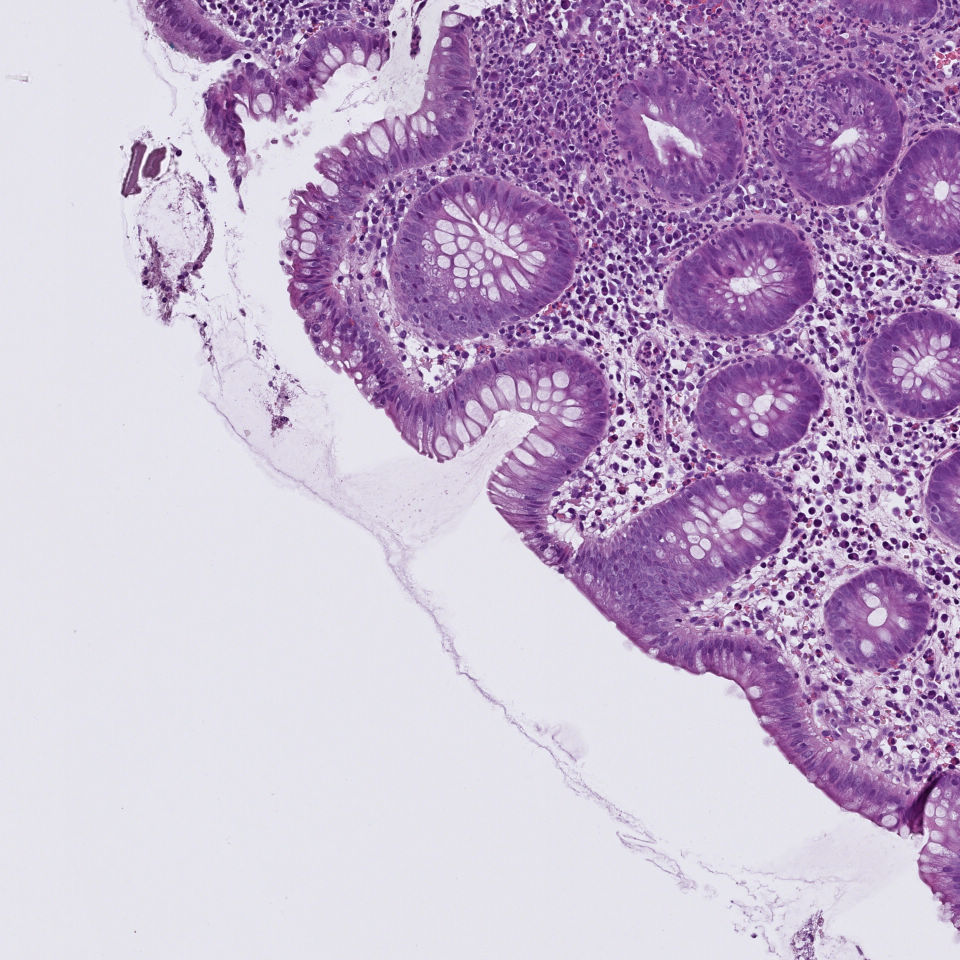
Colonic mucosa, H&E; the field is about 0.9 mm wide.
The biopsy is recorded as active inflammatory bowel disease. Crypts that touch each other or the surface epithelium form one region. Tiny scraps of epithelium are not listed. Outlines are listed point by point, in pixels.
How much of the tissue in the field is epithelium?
About 45%.
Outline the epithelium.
139,0 155,30 177,51 206,64 229,60 239,52 240,45 190,0
385,34 343,28 321,32 308,42 289,70 276,75 248,64 229,82 204,95 204,129 228,158 237,189 254,166 247,152 239,109 255,121 272,121 288,110 302,110 343,66 367,68 375,62 381,68 392,49
450,8 440,18 419,108 353,132 323,155 317,169 335,187 333,193 312,183 298,194 283,250 291,262 290,300 315,349 428,458 449,459 474,445 498,412 531,416 536,424 487,484 499,514 642,652 697,676 733,681 787,760 841,808 894,833 921,837 927,831 919,875 959,932 959,772 943,772 916,793 827,743 806,707 795,669 775,649 752,637 683,624 692,604 735,582 784,541 792,514 774,485 756,473 706,478 611,535 587,537 574,547 551,529 551,501 601,442 612,413 606,379 594,363 574,350 542,346 480,363 441,392 427,392 407,377 366,290 335,288 353,217 367,196 388,178 441,159 470,130 473,20
649,71 617,96 621,147 669,201 684,207 703,202 736,174 743,124 683,72; excluding 644,118 646,117 653,121 662,123 667,126 675,127 686,138 689,139 693,143 695,152 694,153 689,152 678,141 670,135 667,135 664,137 661,136 659,137 657,141 658,145 655,146 650,138 650,133 648,127 644,122
851,71 806,90 776,126 771,142 787,180 833,207 869,194 895,164 904,140 903,117 891,93
831,0 850,16 891,27 928,21 939,5 938,0
561,211 487,177 455,177 424,194 387,260 399,315 449,342 532,316 574,274 579,241
809,248 775,223 731,228 678,267 666,291 669,312 704,334 738,337 778,329 814,292
933,131 916,144 886,192 887,232 917,255 959,249 959,132
817,376 783,357 752,358 721,371 696,408 703,440 733,458 762,457 799,442 825,398
938,311 899,317 866,353 867,380 881,402 919,420 939,418 959,406 959,324
958,451 934,470 925,498 925,510 931,525 959,546
889,566 872,568 843,584 824,612 839,655 865,670 887,669 920,641 931,606 918,580